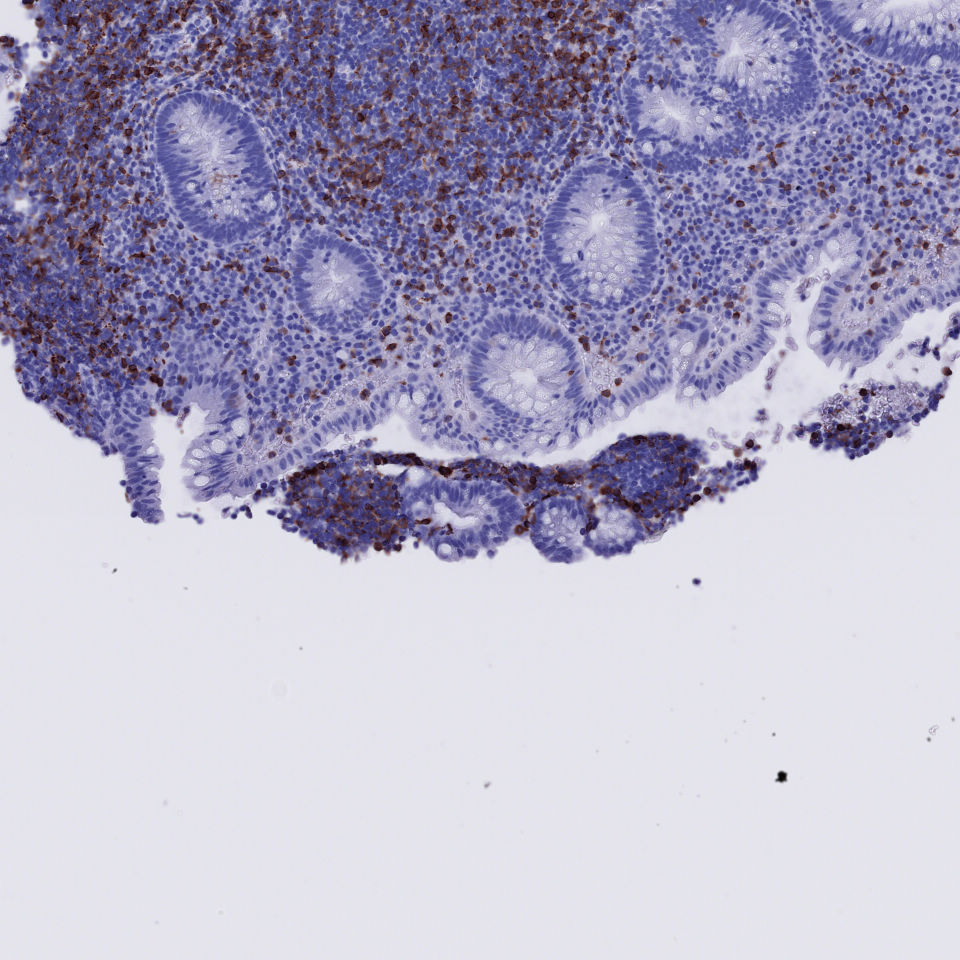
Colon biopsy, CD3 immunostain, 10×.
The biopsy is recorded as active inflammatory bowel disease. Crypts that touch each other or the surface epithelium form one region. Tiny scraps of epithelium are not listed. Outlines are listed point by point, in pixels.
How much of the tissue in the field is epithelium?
About 30%.
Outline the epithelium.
188,92 159,113 156,159 187,226 206,239 232,244 276,216 280,188 262,136 246,113 219,96
624,90 637,155 665,175 690,175 704,160 747,152 753,120 805,119 820,85 796,23 765,1 671,0 662,22 691,47 692,71 648,64
813,0 823,22 870,56 913,72 959,69 959,0
959,259 933,262 928,284 866,327 852,330 844,324 843,309 865,264 869,241 859,223 843,221 810,236 767,268 755,284 750,329 714,366 700,364 711,329 696,316 663,330 644,368 617,387 592,389 577,343 559,327 535,315 499,313 485,322 468,353 465,379 478,416 472,426 450,408 436,380 411,373 370,401 328,416 295,447 244,465 240,448 249,419 234,374 209,362 195,365 172,387 164,406 171,416 186,417 193,409 204,415 203,431 189,442 182,460 187,472 183,483 198,502 248,495 316,458 336,439 368,432 394,416 405,420 412,436 426,447 472,454 482,464 497,465 514,456 528,459 536,453 548,456 572,449 672,390 677,399 692,403 719,397 768,354 791,320 787,301 792,286 809,281 819,268 823,286 809,317 809,347 827,366 837,363 850,374 869,366 915,314 959,302
300,235 292,254 298,306 319,329 336,337 361,327 383,294 374,262 338,235
594,163 572,174 548,209 544,261 583,304 620,310 659,279 656,217 628,172
129,402 111,418 111,436 124,463 126,493 134,513 157,525 164,518 160,481 164,458 155,443 156,412 148,400
397,478 413,536 443,562 473,558 520,535 525,525 516,497 499,486 453,482 416,467
530,523 536,549 557,563 570,563 585,550 604,557 627,554 645,536 640,516 612,499 554,499 537,508